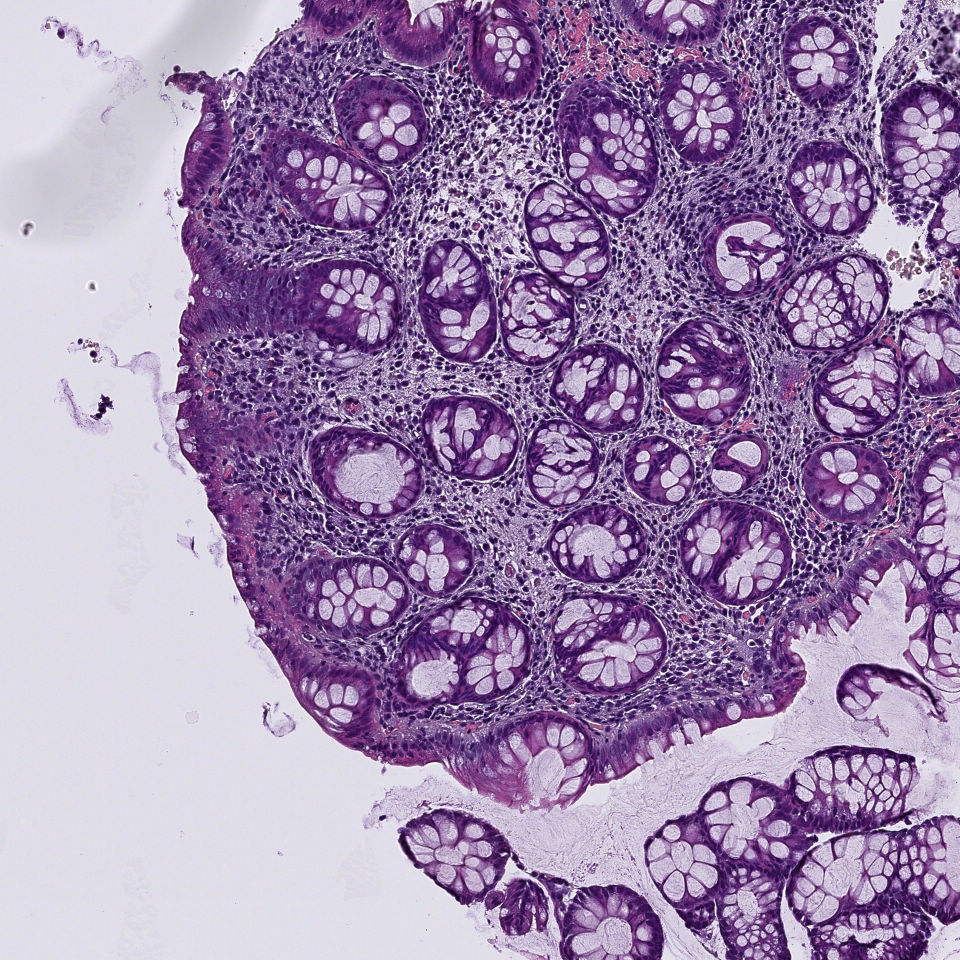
Colonic mucosa, H&E; the field is about 0.9 mm wide.
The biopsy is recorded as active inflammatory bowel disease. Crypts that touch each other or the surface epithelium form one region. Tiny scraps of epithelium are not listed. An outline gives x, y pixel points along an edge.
Epithelium:
204,73 181,73 173,77 179,89 201,96 200,119 187,143 181,168 182,194 178,202 184,208 195,204 223,170 233,137 221,88
395,81 382,77 353,80 334,102 339,125 365,161 295,130 271,134 262,146 269,177 311,222 340,231 361,231 376,226 394,201 392,188 366,161 384,167 402,165 423,148 429,135 429,122 418,97
302,23 328,38 373,19 390,54 419,66 440,60 458,31 466,30 477,82 486,92 512,101 528,93 542,67 541,45 528,17 536,0 495,0 487,4 451,0 418,13 412,11 407,0 301,0
594,80 576,82 561,104 565,184 539,184 524,205 537,269 518,275 498,302 487,268 467,245 443,240 426,252 418,310 445,358 472,364 500,333 515,362 551,363 577,336 577,305 612,266 597,214 624,219 653,195 660,156 648,119
613,0 644,37 662,46 683,48 708,46 715,41 731,2 685,0 677,11 670,13 670,0
689,59 664,79 660,112 678,153 692,163 710,165 738,145 743,111 736,84 723,65
810,16 788,31 782,64 793,91 806,106 830,109 853,90 861,61 855,43 838,25
918,83 883,114 888,188 898,212 929,219 929,249 943,260 958,259 959,241 945,225 945,199 959,187 959,102 935,85
185,218 181,240 195,279 190,288 193,301 179,326 175,391 181,398 175,423 179,447 200,475 208,507 224,533 232,577 259,635 300,704 344,746 393,766 439,763 465,787 512,808 525,806 532,798 528,774 531,759 543,751 554,751 566,770 554,804 567,806 589,787 619,780 652,760 655,747 667,752 675,745 676,735 687,736 688,725 695,725 706,736 743,720 784,711 807,678 805,663 793,643 806,633 823,637 833,634 835,626 849,629 861,613 857,603 867,603 885,575 904,565 914,571 904,587 906,604 911,610 925,610 925,622 912,636 927,648 927,662 912,664 923,681 897,668 858,664 841,678 837,701 846,714 863,714 882,694 874,682 883,681 919,691 934,703 937,698 930,673 959,679 959,664 944,662 945,653 938,648 942,637 937,631 937,620 944,618 952,632 959,632 959,552 952,553 939,540 925,540 927,529 944,528 949,517 945,485 959,481 958,438 933,448 918,465 914,475 918,515 911,532 903,538 874,541 827,598 787,612 776,625 770,644 752,656 752,669 761,682 740,695 669,708 631,724 608,741 597,740 565,714 545,711 474,732 421,728 385,734 377,724 377,692 371,676 356,667 319,659 288,629 296,624 342,639 378,633 404,614 412,588 441,599 461,586 475,564 473,549 457,531 425,523 398,542 396,566 365,556 335,558 323,553 303,564 279,589 261,583 248,551 251,501 227,489 222,473 225,449 234,440 255,433 257,420 240,413 219,421 209,416 201,396 197,352 202,344 229,332 305,330 310,333 314,361 346,373 360,355 372,354 398,336 404,315 402,292 387,273 353,259 327,259 295,269 256,266 206,230 195,215
705,241 703,267 716,293 743,299 778,284 775,316 787,338 829,359 812,395 828,432 874,434 897,416 904,386 925,397 959,388 959,323 947,311 913,312 895,342 882,334 891,285 878,261 850,252 796,270 789,236 764,215 724,222
815,141 796,155 785,184 796,211 808,226 821,234 844,238 860,230 872,217 878,192 869,170 854,153 830,141
593,343 572,351 555,369 550,393 569,419 543,420 526,451 526,481 544,506 576,509 547,540 553,563 572,579 610,585 639,566 648,549 647,536 631,514 615,505 594,503 601,456 593,434 636,427 646,394 632,358 610,345
705,317 686,322 664,342 656,375 662,398 677,416 713,429 728,424 744,405 752,365 741,337
310,445 315,483 329,502 359,519 392,520 423,493 421,461 386,435 339,426 318,435; excluding 354,457 391,457 391,471 400,474 401,479 391,489 391,496 385,502 355,500 341,488 341,475
432,400 420,419 420,431 436,468 462,480 484,482 510,467 522,443 510,414 482,396
638,441 626,455 624,465 632,489 647,501 667,507 687,501 697,482 689,454 662,436
707,501 677,536 684,572 723,604 746,606 770,596 793,562 784,527 754,506
751,433 738,434 719,446 711,463 715,471 737,476 742,490 748,489 766,473 770,461 766,443
821,448 803,473 805,494 812,505 842,523 874,517 886,504 891,487 883,460 870,449 851,444
527,626 503,605 472,592 443,604 395,655 396,692 415,709 483,705 507,695 531,669 534,641; excluding 451,662 455,667 454,678 449,679 443,688 431,694 422,694 414,687 415,670 421,665 436,661
566,594 550,624 566,681 580,691 613,696 639,689 659,672 668,641 652,612 609,593
911,756 839,745 807,757 781,786 720,782 647,840 644,860 672,858 675,845 713,856 701,863 711,883 684,872 681,895 666,900 699,931 716,916 728,959 792,958 784,896 813,959 920,959 933,918 959,921 959,890 937,869 959,817 910,824 924,813 909,806 919,775; excluding 860,838 863,841 863,850 858,858 862,864 861,883 845,895 836,895 834,898 837,902 836,910 829,917 817,920 817,910 811,908 810,903 817,894 824,893 825,888 810,877 807,869 820,868 823,872 827,871 826,865 816,857 816,852 820,847 818,835 823,833 834,835 829,841 834,861 839,859 836,850 839,842; excluding 747,787 750,805 759,801 767,801 771,804 771,809 760,822 758,832 751,838 746,838 743,848 739,850 735,844 729,843 733,824 731,822 715,822 713,817 732,808 734,789
399,833 399,843 416,868 458,902 483,904 509,935 544,932 554,916 564,959 662,958 660,919 643,897 621,884 579,886 533,871 535,881 516,879 499,890 511,847 492,825 459,810 435,810; excluding 629,928 629,947 620,954 611,954 603,947 588,951 581,951 577,948 578,939 592,936 608,920 620,921
Epithelium makes up about 55% of the tissue, in 23 regions, 7 cut by the border.